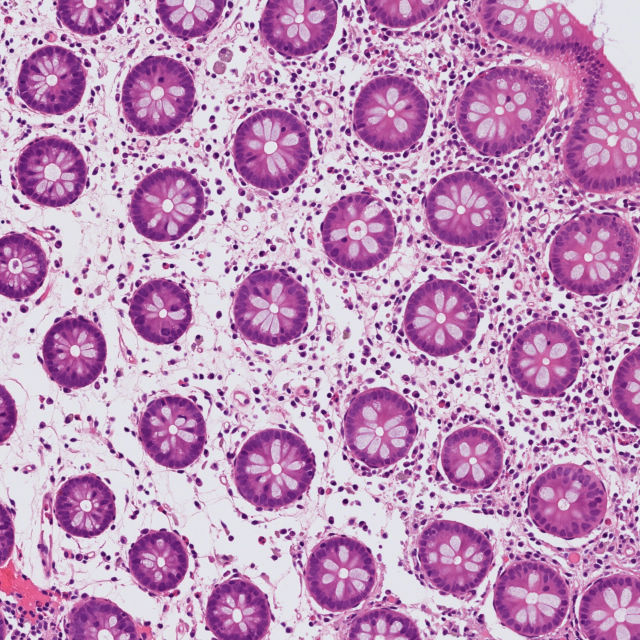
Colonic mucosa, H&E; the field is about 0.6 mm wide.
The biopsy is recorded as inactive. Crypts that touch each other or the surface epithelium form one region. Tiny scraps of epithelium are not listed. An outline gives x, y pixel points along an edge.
Epithelium:
47,46 24,61 17,88 31,109 58,116 74,109 82,100 87,75 73,52 65,47
57,14 70,30 93,37 115,25 125,0 57,0
164,55 150,56 139,63 122,88 126,118 139,132 152,137 175,130 191,115 195,103 191,74 181,62
156,9 164,26 187,40 204,36 218,24 226,0 195,0 190,10 185,0 156,0
283,109 254,114 238,128 233,144 239,173 269,191 291,185 304,172 312,154 307,129
266,5 260,31 281,54 301,57 315,53 334,35 338,10 333,0 270,0
398,76 371,81 354,106 358,136 372,148 387,153 415,143 423,135 429,117 429,105 422,92
370,13 383,25 406,29 435,15 448,0 365,0
551,74 522,66 483,72 458,103 457,125 468,144 498,157 531,142 554,105 557,85
481,0 485,30 572,73 580,102 563,149 569,176 599,195 638,192 639,101 600,40 560,4 531,9 529,0
11,233 0,239 0,294 10,299 22,299 42,286 49,263 34,239 23,233
39,138 18,160 22,193 31,201 54,209 73,203 81,195 88,176 82,154 66,139
179,168 164,168 149,175 134,191 129,206 137,231 158,243 183,237 203,214 206,200 195,177
367,192 341,198 328,211 321,225 326,254 338,265 356,272 374,268 392,251 397,232 385,204
463,171 442,179 425,202 425,217 440,239 469,248 496,238 507,222 508,210 487,179
611,214 572,219 552,243 550,268 556,280 575,293 592,297 608,293 633,270 638,240 624,221
83,317 61,321 44,339 44,358 40,362 55,382 68,389 79,389 95,381 104,369 108,353 103,333
154,278 136,292 130,304 130,317 144,339 165,346 187,332 194,313 189,294 167,278
260,271 239,288 233,312 246,338 279,347 301,334 308,319 309,298 303,286 286,271
436,279 411,296 404,327 416,347 441,358 462,351 472,342 480,313 465,288 452,280
541,321 531,324 517,337 509,352 508,369 526,393 552,398 573,383 582,362 582,353 577,339 566,326
637,348 620,363 613,381 612,398 624,418 639,427 639,348
0,502 0,566 7,561 12,554 16,541 15,527 9,511
0,384 0,444 2,444 14,431 18,421 18,411 12,396
85,474 70,479 61,488 55,502 55,516 68,533 90,539 111,525 117,508 115,496 95,475
168,395 154,400 142,415 139,439 156,463 181,469 201,455 207,441 207,426 194,403 180,395
266,429 243,446 234,480 247,501 275,510 303,496 315,476 316,462 298,436 282,429
376,388 353,401 344,419 345,438 357,458 370,467 385,468 409,452 418,425 413,407 402,396
462,428 446,439 442,467 448,478 460,488 481,490 491,486 499,477 505,453 502,444 490,432 477,427
564,463 538,478 530,491 528,508 540,530 570,541 598,528 608,494 598,476 580,465
69,615 71,639 99,639 103,630 112,639 139,639 132,618 107,599 92,598 80,603
165,529 152,531 142,537 129,552 133,575 143,586 154,592 165,592 177,587 184,579 190,564 186,549 180,540
217,587 206,608 206,621 218,639 262,639 269,628 271,611 260,589 242,580 229,580
350,537 322,542 307,563 306,585 311,596 333,612 348,610 366,600 378,575 369,548
347,638 421,639 421,635 413,621 403,614 389,609 376,609 359,616 353,622
435,521 417,542 424,572 447,594 465,596 475,592 491,569 493,547 470,526 451,520
524,561 511,566 498,579 494,607 506,627 524,637 538,637 561,624 570,593 557,571 543,563
637,577 618,574 600,579 588,590 579,608 579,622 588,639 639,639
Epithelium makes up about 40% of the tissue, in 38 regions, 14 cut by the border.